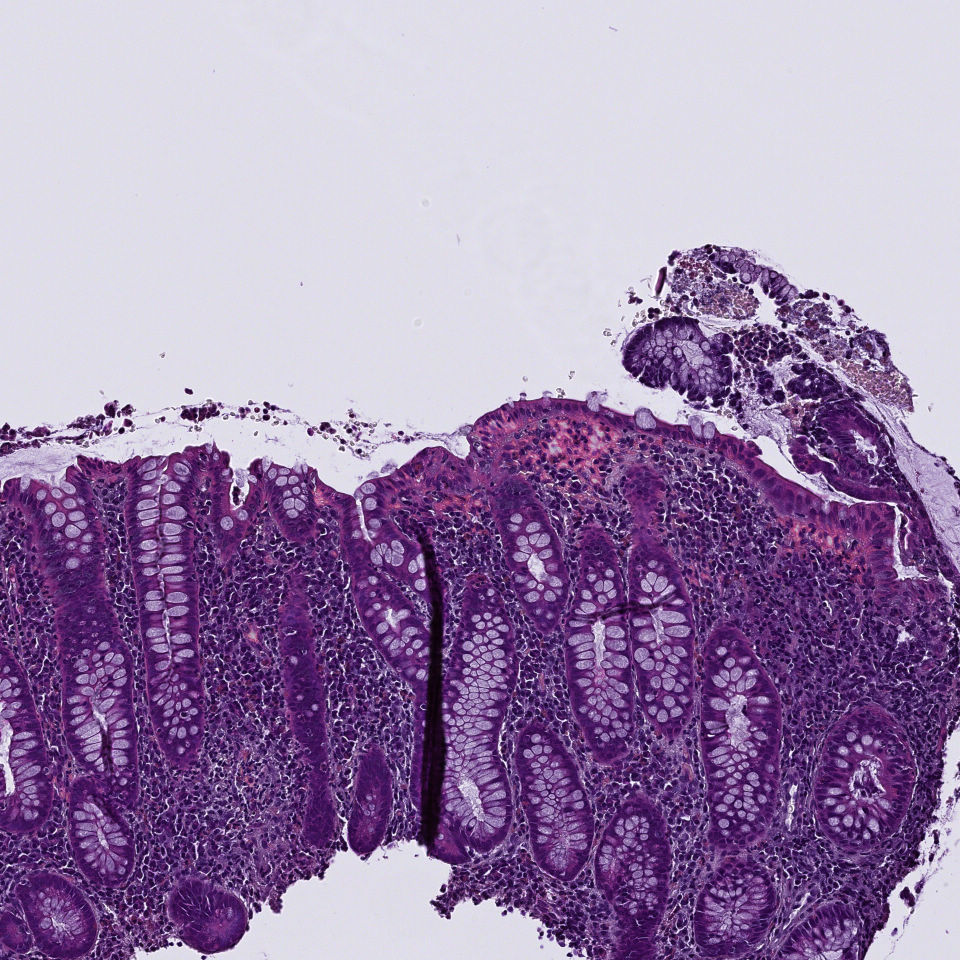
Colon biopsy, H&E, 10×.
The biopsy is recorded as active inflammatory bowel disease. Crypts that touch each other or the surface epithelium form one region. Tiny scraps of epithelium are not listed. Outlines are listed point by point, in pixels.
Epithelium makes up about 45% of the tissue, in 16 regions, 7 cut by the border.
Epithelium:
(718, 252) (715, 261) (720, 269) (737, 276) (747, 284) (757, 283) (780, 308) (785, 311) (790, 309) (798, 293) (784, 275) (767, 266) (754, 263) (743, 254) (733, 250) (721, 249)
(959, 624) (959, 569) (945, 553) (922, 500) (911, 484) (879, 474) (860, 448) (860, 443) (865, 442) (874, 446) (881, 456) (886, 456) (890, 449) (887, 431) (882, 424) (868, 419) (852, 404) (842, 401) (840, 383) (813, 362) (793, 367) (797, 377) (785, 387) (803, 400) (820, 400) (829, 405) (824, 412) (824, 425) (835, 441) (837, 459) (830, 463) (812, 454) (811, 442) (801, 434) (794, 435) (787, 442) (789, 452) (799, 470) (810, 475) (822, 473) (836, 490) (855, 500) (852, 503) (830, 499) (785, 478) (762, 458) (762, 450) (755, 443) (722, 432) (713, 422) (694, 416) (685, 423) (670, 423) (648, 408) (639, 408) (632, 413) (621, 412) (594, 396) (584, 400) (546, 396) (504, 404) (477, 422) (479, 432) (488, 439) (540, 422) (581, 421) (616, 432) (686, 442) (713, 451) (741, 468) (781, 513) (799, 517) (836, 534) (858, 538) (866, 549) (877, 585) (876, 605) (888, 618) (898, 619) (912, 608) (943, 594) (945, 588) (939, 578) (942, 575) (953, 584)
(626, 346) (623, 363) (649, 388) (671, 388) (695, 402) (722, 399) (734, 377) (728, 337) (707, 335) (693, 318) (650, 323)
(0, 479) (0, 503) (21, 510) (31, 524) (57, 610) (64, 734) (87, 773) (69, 793) (68, 834) (77, 864) (93, 882) (117, 887) (136, 861) (125, 820) (140, 789) (134, 663) (108, 602) (94, 482) (117, 475) (128, 480) (125, 509) (148, 706) (170, 762) (192, 765) (205, 734) (193, 543) (201, 482) (224, 553) (242, 540) (264, 504) (299, 542) (313, 533) (322, 503) (339, 521) (360, 618) (415, 695) (410, 796) (427, 850) (459, 865) (506, 838) (515, 809) (499, 740) (520, 663) (504, 594) (485, 577) (469, 583) (444, 673) (438, 565) (390, 518) (401, 495) (474, 489) (473, 460) (427, 447) (352, 493) (335, 490) (311, 468) (256, 460) (243, 498) (233, 488) (229, 455) (207, 443) (124, 462) (80, 455) (58, 483) (25, 475)
(500, 475) (491, 481) (489, 495) (507, 575) (528, 616) (547, 632) (564, 612) (570, 574) (560, 541) (529, 483) (519, 475)
(646, 464) (629, 467) (620, 480) (639, 522) (630, 590) (613, 543) (593, 530) (581, 542) (579, 580) (564, 621) (572, 708) (589, 747) (604, 763) (627, 752) (636, 703) (654, 730) (670, 739) (689, 722) (695, 703) (693, 607) (676, 562) (659, 539) (665, 485)
(0, 634) (0, 826) (26, 834) (48, 818) (54, 785) (27, 677)
(293, 599) (280, 616) (280, 656) (291, 726) (309, 767) (304, 836) (321, 848) (335, 836) (337, 819) (330, 789) (326, 694) (305, 605)
(722, 625) (704, 650) (700, 739) (708, 839) (728, 856) (698, 897) (693, 927) (707, 955) (731, 959) (763, 940) (779, 904) (769, 874) (738, 854) (766, 832) (779, 803) (782, 708) (743, 635)
(378, 750) (361, 758) (347, 828) (351, 847) (361, 854) (379, 846) (392, 814) (393, 779)
(532, 724) (516, 742) (514, 763) (522, 785) (521, 801) (536, 860) (548, 874) (565, 882) (589, 860) (595, 816) (571, 755) (554, 732)
(875, 706) (861, 707) (838, 724) (821, 748) (814, 781) (822, 830) (856, 853) (879, 846) (898, 829) (915, 781) (906, 741)
(31, 876) (16, 891) (25, 918) (8, 911) (1, 917) (0, 938) (4, 946) (21, 954) (38, 948) (59, 959) (77, 959) (88, 953) (95, 944) (98, 926) (82, 893) (61, 876)
(179, 885) (169, 900) (169, 911) (185, 941) (201, 952) (220, 952) (236, 945) (248, 925) (241, 901) (199, 879)
(641, 797) (618, 809) (593, 860) (596, 883) (619, 919) (613, 959) (658, 959) (658, 929) (670, 894) (672, 851) (661, 810)
(869, 928) (852, 907) (829, 904) (791, 932) (775, 959) (859, 959) (866, 950)